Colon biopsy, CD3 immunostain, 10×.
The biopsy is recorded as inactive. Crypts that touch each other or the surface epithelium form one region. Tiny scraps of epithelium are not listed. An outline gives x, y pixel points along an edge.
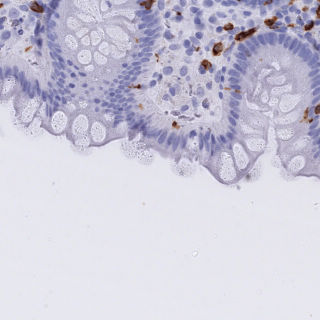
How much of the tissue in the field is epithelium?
About 70%.
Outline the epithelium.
(0, 56) (0, 104) (10, 102) (25, 129) (38, 124) (76, 148) (125, 141) (196, 162) (226, 187) (256, 178) (272, 131) (283, 172) (319, 181) (319, 54) (284, 30) (241, 38) (224, 68) (220, 117) (193, 125) (169, 119) (149, 94) (165, 33) (157, 0) (49, 0) (46, 61)
(230, 0) (248, 9) (260, 11) (272, 10) (290, 0)